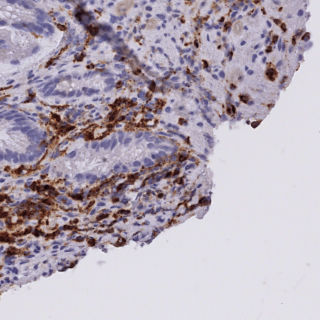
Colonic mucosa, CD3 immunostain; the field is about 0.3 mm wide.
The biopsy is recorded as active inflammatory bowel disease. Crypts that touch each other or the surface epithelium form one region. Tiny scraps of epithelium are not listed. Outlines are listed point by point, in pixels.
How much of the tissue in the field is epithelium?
About 20%.
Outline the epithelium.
0,111 0,166 27,166 47,155 50,149 48,135 26,112 18,108
34,0 0,0 0,65 21,67 40,55 45,43 53,41 57,35 54,19
25,76 27,86 47,101 96,99 112,95 119,88 119,80 105,66 73,70 40,66 29,70
181,147 170,136 149,129 84,135 47,166 43,174 50,180 92,183 128,169 161,166